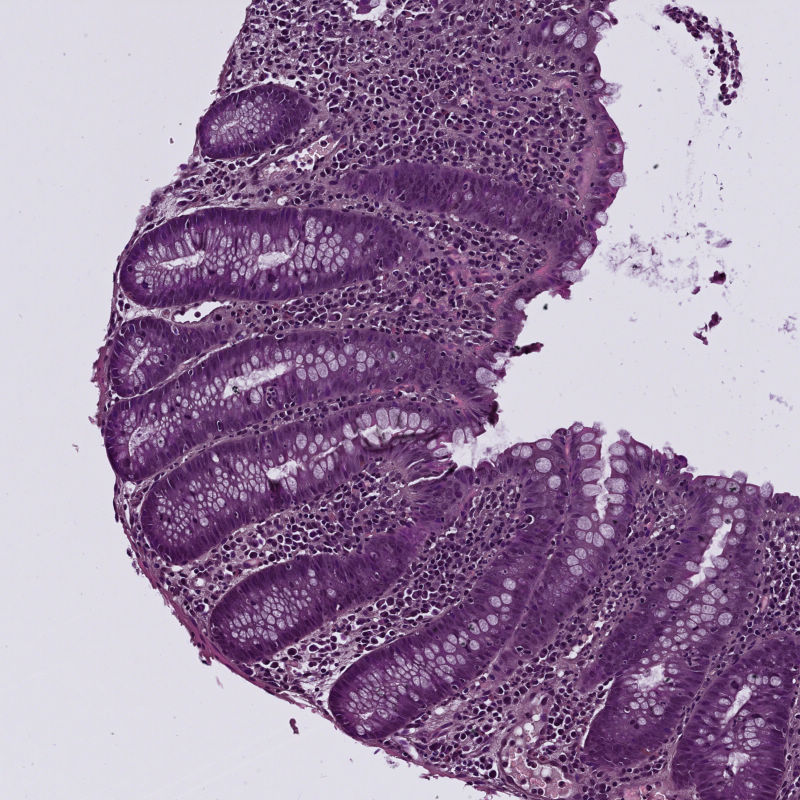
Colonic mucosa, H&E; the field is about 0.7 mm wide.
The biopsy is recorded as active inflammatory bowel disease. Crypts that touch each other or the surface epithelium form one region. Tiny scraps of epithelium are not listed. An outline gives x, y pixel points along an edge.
Epithelium:
(615, 0) (590, 0) (582, 12) (516, 30) (496, 48) (505, 57) (543, 55) (574, 63) (594, 139) (578, 208) (467, 169) (402, 162) (344, 173) (341, 186) (351, 197) (473, 219) (549, 252) (546, 269) (499, 304) (492, 338) (482, 348) (456, 354) (421, 336) (334, 329) (253, 338) (224, 349) (236, 331) (231, 320) (204, 328) (151, 316) (125, 323) (110, 344) (107, 374) (124, 399) (110, 411) (102, 433) (112, 448) (112, 469) (129, 483) (288, 404) (402, 386) (439, 387) (459, 401) (447, 408) (382, 398) (321, 421) (295, 422) (207, 449) (152, 487) (141, 509) (142, 529) (161, 557) (182, 565) (240, 528) (336, 489) (371, 462) (392, 463) (407, 476) (410, 520) (402, 529) (374, 537) (350, 555) (300, 556) (268, 567) (223, 598) (209, 631) (212, 647) (230, 664) (270, 658) (379, 598) (407, 570) (425, 537) (450, 527) (475, 492) (503, 479) (520, 486) (518, 532) (469, 597) (363, 657) (334, 684) (329, 709) (335, 723) (359, 742) (385, 739) (460, 693) (506, 646) (498, 662) (502, 674) (544, 646) (609, 566) (629, 530) (642, 483) (651, 479) (685, 509) (685, 528) (642, 599) (576, 681) (583, 691) (613, 681) (589, 730) (583, 762) (609, 773) (636, 764) (672, 735) (712, 658) (745, 619) (759, 569) (762, 518) (799, 518) (795, 495) (740, 474) (696, 475) (681, 455) (633, 439) (611, 445) (605, 458) (602, 433) (580, 423) (475, 466) (458, 467) (449, 450) (496, 424) (496, 386) (516, 354) (527, 307) (543, 293) (567, 294) (578, 281) (624, 182) (625, 144) (607, 109) (609, 85) (596, 53); excluding (221, 349) (219, 352) (213, 354) (208, 359) (196, 367) (184, 372) (181, 375) (171, 380) (166, 385) (160, 388) (157, 387) (157, 385) (171, 375) (184, 362) (207, 352) (211, 349) (218, 347)
(315, 108) (285, 85) (256, 85) (210, 107) (196, 130) (198, 144) (215, 160) (263, 154) (307, 127)
(424, 248) (408, 230) (356, 212) (212, 207) (147, 233) (126, 254) (120, 283) (153, 310) (281, 302) (379, 277)
(796, 639) (763, 643) (714, 682) (676, 748) (676, 788) (694, 788) (699, 799) (777, 798) (799, 675)
Epithelium makes up about 55% of the tissue, in 4 regions, 2 cut by the border.